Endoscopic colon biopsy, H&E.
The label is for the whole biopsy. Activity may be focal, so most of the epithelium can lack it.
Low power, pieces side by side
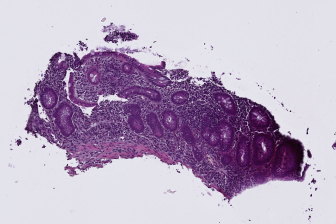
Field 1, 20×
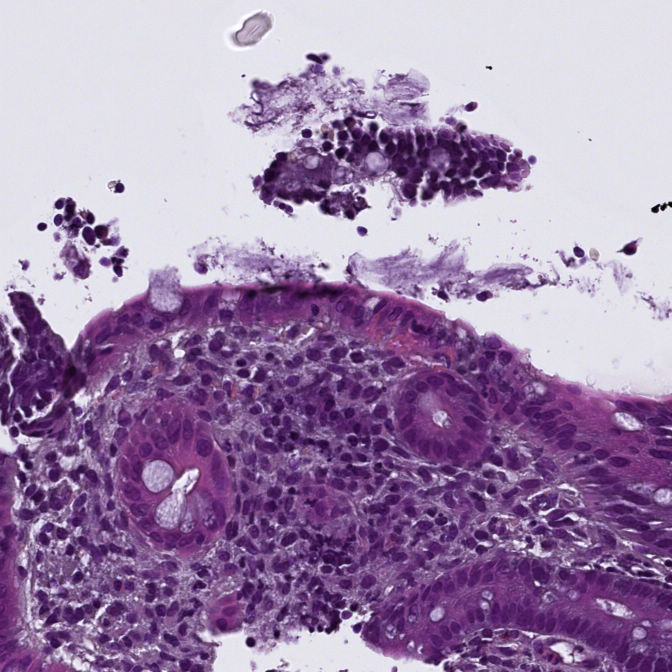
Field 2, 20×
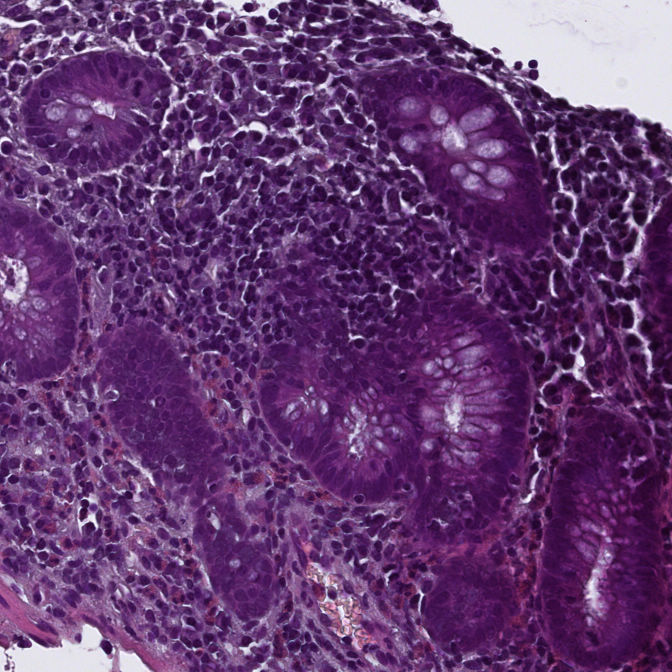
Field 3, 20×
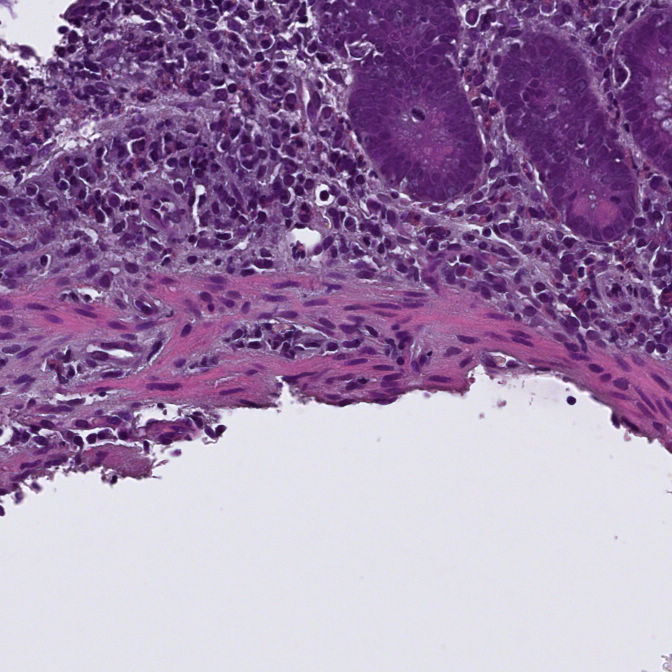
Inactive: the epithelium is free of neutrophils.